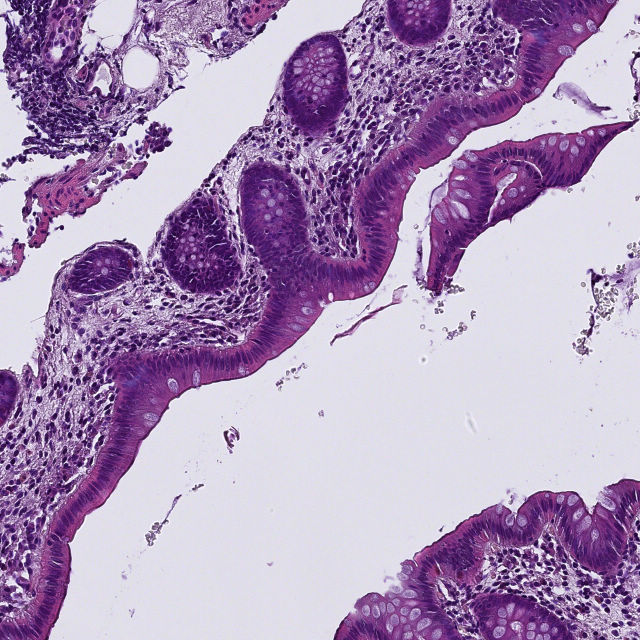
Colon biopsy, H&E, 10×.
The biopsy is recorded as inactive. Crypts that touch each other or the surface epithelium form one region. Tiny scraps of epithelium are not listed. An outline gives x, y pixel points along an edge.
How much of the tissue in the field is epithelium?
About 40%.
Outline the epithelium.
(619, 0) (496, 0) (495, 14) (521, 36) (514, 81) (487, 94) (440, 98) (360, 188) (355, 201) (360, 253) (352, 260) (332, 259) (313, 249) (303, 195) (288, 172) (260, 162) (244, 173) (241, 227) (268, 276) (268, 299) (259, 323) (239, 345) (132, 352) (115, 361) (117, 398) (107, 441) (90, 473) (53, 516) (34, 598) (17, 617) (0, 624) (0, 639) (49, 638) (68, 591) (77, 531) (116, 490) (170, 403) (190, 389) (248, 377) (299, 340) (327, 306) (373, 293) (395, 254) (404, 204) (421, 171) (449, 157) (473, 132) (510, 120) (537, 99) (563, 64) (599, 31)
(331, 33) (320, 33) (303, 42) (283, 72) (284, 107) (294, 124) (310, 135) (332, 125) (348, 99) (346, 54)
(387, 0) (391, 29) (400, 40) (415, 47) (436, 42) (445, 33) (453, 11) (452, 0)
(634, 123) (507, 140) (462, 155) (430, 215) (429, 288) (439, 289) (456, 273) (466, 248) (487, 228) (511, 219) (548, 190) (578, 183) (597, 156)
(130, 255) (113, 246) (91, 250) (74, 265) (68, 278) (70, 288) (77, 294) (90, 295) (118, 287) (132, 272) (134, 263)
(194, 198) (171, 222) (162, 259) (181, 288) (211, 295) (232, 287) (242, 267) (218, 205) (209, 197)
(5, 371) (0, 371) (0, 428) (14, 409) (20, 389) (15, 377)
(639, 481) (608, 487) (592, 506) (573, 491) (546, 490) (516, 509) (484, 510) (406, 562) (398, 586) (359, 599) (334, 639) (463, 639) (439, 604) (440, 584) (471, 580) (493, 546) (524, 546) (546, 527) (580, 563) (614, 569) (639, 516)
(475, 606) (486, 639) (575, 639) (561, 620) (528, 597) (490, 594)